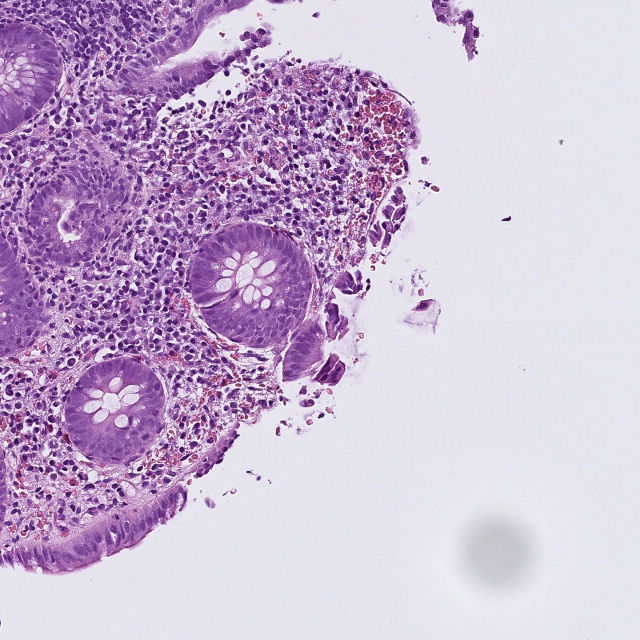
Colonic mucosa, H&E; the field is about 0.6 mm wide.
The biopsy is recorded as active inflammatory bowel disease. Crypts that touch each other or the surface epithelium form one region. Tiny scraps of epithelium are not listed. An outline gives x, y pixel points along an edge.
Epithelium makes up about 30% of the tissue, in 12 regions, 6 cut by the border.
Epithelium:
(26, 24) (0, 25) (0, 135) (14, 131) (43, 108) (63, 71) (56, 46) (43, 32)
(290, 0) (211, 0) (173, 33) (125, 66) (117, 78) (119, 93) (135, 99) (154, 100) (161, 105) (170, 100) (180, 99) (209, 81) (233, 62) (245, 64) (254, 50) (264, 48) (271, 43) (269, 30) (260, 28) (254, 33) (246, 31) (240, 37) (242, 41) (248, 42) (246, 47) (235, 50) (227, 57) (220, 57) (213, 53) (203, 59) (183, 61) (172, 68) (167, 67) (173, 57) (188, 51) (209, 24) (218, 17) (241, 9) (253, 0) (268, 1) (276, 5)
(431, 0) (431, 8) (437, 22) (447, 26) (461, 25) (464, 28) (461, 44) (467, 58) (472, 60) (478, 54) (476, 41) (479, 37) (479, 27) (473, 23) (474, 12) (468, 8) (459, 9) (454, 5) (454, 0)
(0, 233) (1, 358) (20, 352) (37, 340) (45, 317) (45, 305) (29, 273)
(112, 167) (86, 161) (72, 165) (32, 198) (28, 223) (45, 258) (71, 266) (90, 259) (113, 237) (131, 188)
(206, 242) (192, 264) (189, 288) (210, 328) (254, 349) (280, 344) (292, 332) (283, 360) (285, 381) (308, 377) (321, 384) (337, 383) (344, 366) (335, 356) (325, 358) (326, 341) (342, 339) (349, 321) (329, 296) (324, 321) (307, 317) (314, 274) (303, 252) (280, 232) (256, 223) (229, 226)
(399, 186) (395, 189) (390, 198) (390, 203) (383, 211) (385, 219) (378, 221) (368, 233) (368, 238) (374, 246) (380, 243) (382, 248) (388, 247) (392, 236) (401, 230) (405, 221) (408, 205) (403, 190)
(125, 357) (89, 369) (65, 405) (70, 441) (105, 467) (134, 459) (155, 441) (162, 427) (165, 394) (152, 370); excluding (138, 388) (135, 392) (132, 391) (125, 394) (119, 400) (120, 407) (113, 412) (105, 410) (101, 407) (99, 407) (91, 412) (88, 412) (85, 410) (85, 406) (88, 403) (102, 401) (105, 394) (117, 395) (127, 387) (137, 387)
(362, 272) (360, 270) (357, 270) (353, 273) (344, 272) (336, 280) (335, 287) (342, 293) (348, 295) (359, 293) (364, 285) (362, 282)
(188, 489) (174, 486) (140, 506) (127, 508) (96, 522) (68, 540) (31, 541) (10, 550) (0, 548) (0, 566) (19, 565) (27, 572) (35, 572) (39, 568) (50, 575) (84, 569) (103, 557) (136, 546) (157, 526) (173, 518) (185, 508)
(0, 444) (0, 538) (10, 502) (6, 456)
(235, 429) (231, 429) (215, 447) (196, 463) (192, 469) (192, 473) (196, 478) (206, 475) (215, 465) (222, 462) (225, 454) (238, 438) (238, 432)